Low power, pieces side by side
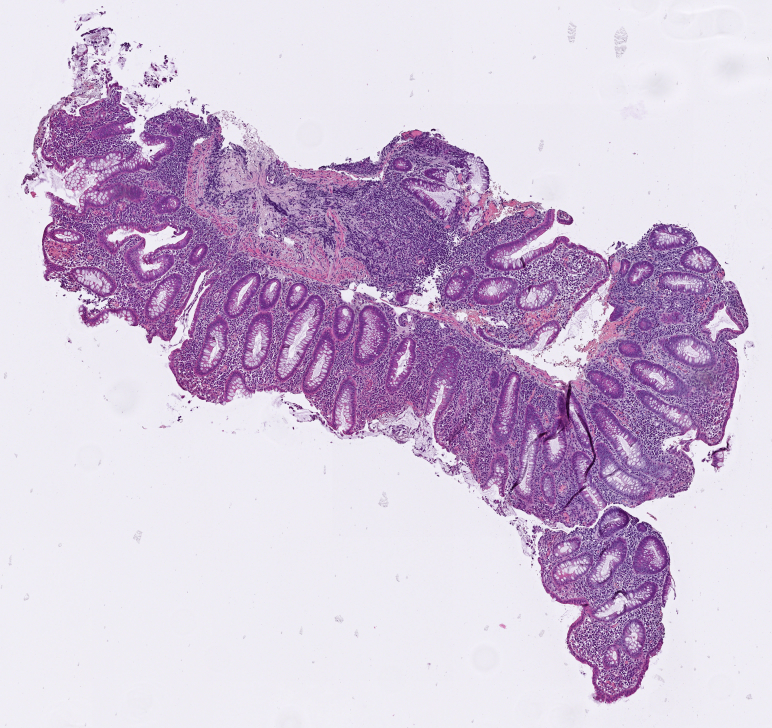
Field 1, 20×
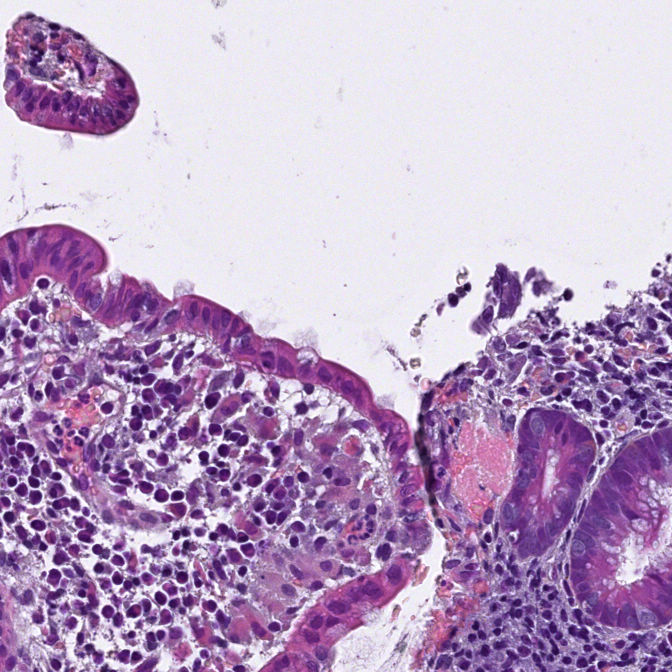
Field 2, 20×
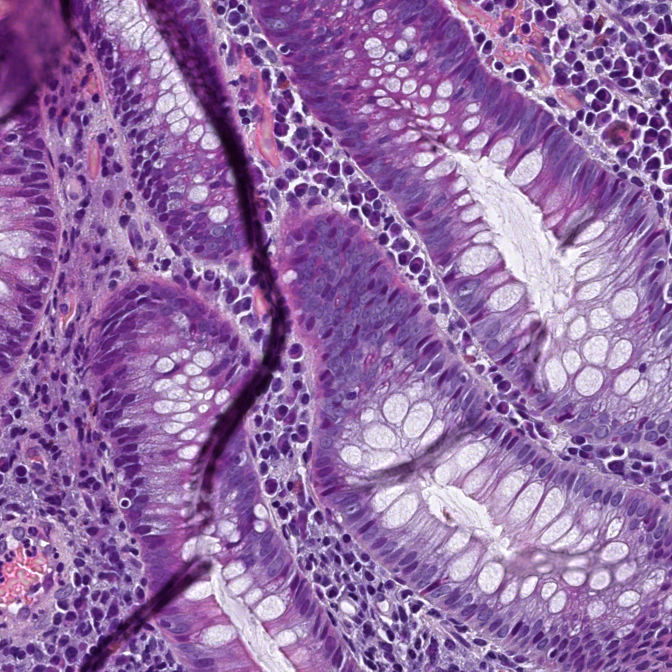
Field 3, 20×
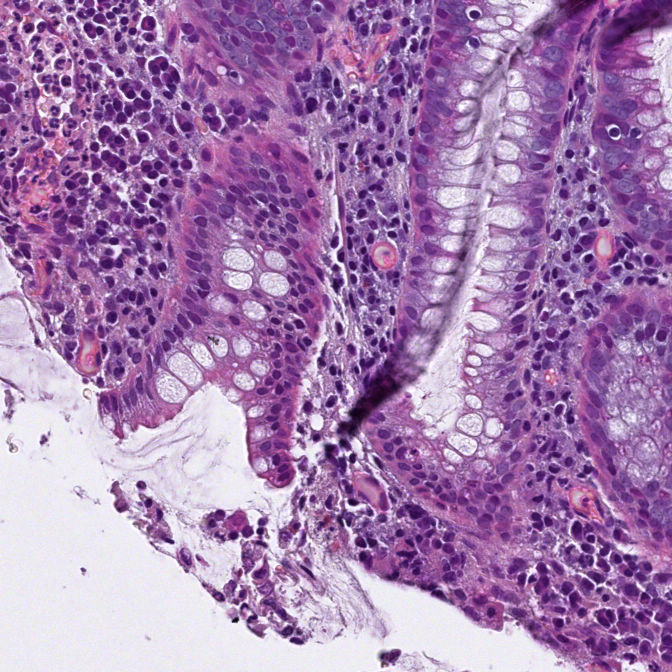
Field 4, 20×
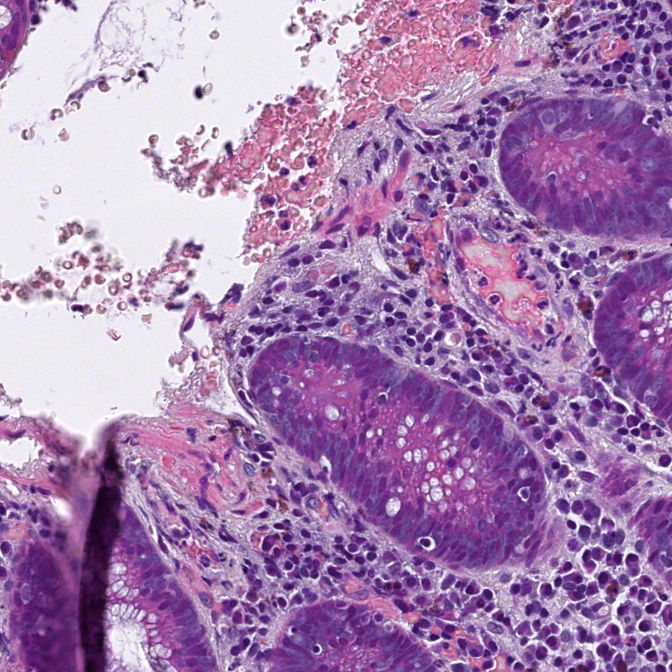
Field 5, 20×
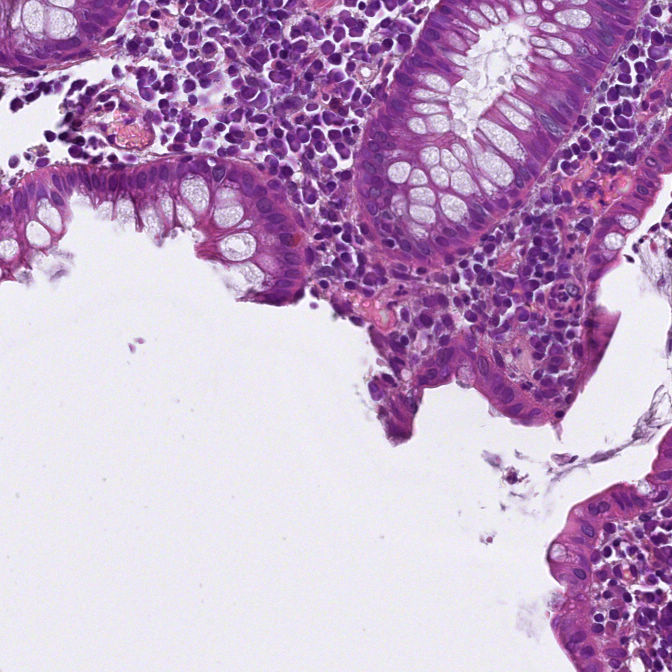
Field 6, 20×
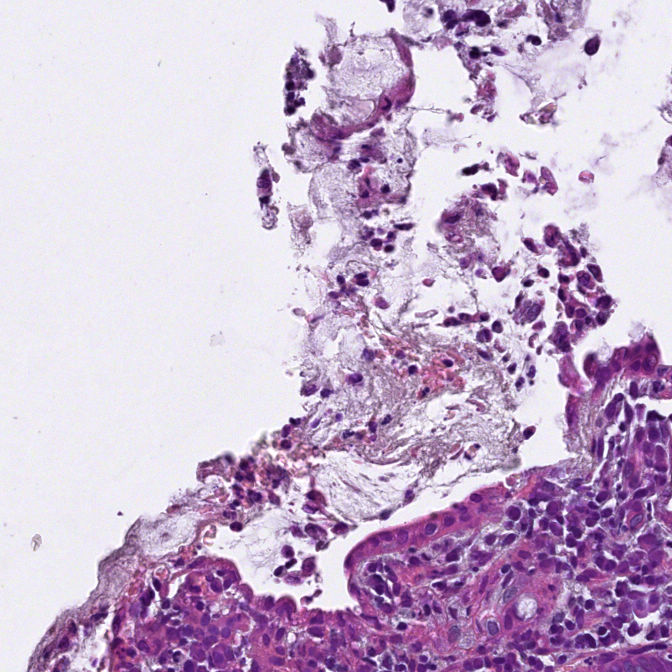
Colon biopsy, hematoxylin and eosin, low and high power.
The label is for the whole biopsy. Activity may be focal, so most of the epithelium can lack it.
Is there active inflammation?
Inflammatory bowel disease, active.